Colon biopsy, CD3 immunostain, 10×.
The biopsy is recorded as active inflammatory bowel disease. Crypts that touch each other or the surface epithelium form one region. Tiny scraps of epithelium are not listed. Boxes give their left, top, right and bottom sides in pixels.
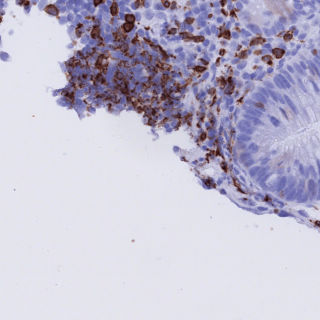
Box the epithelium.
left=231, top=45, right=319, bottom=205
left=231, top=0, right=319, bottom=38
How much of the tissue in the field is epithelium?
About 25%.